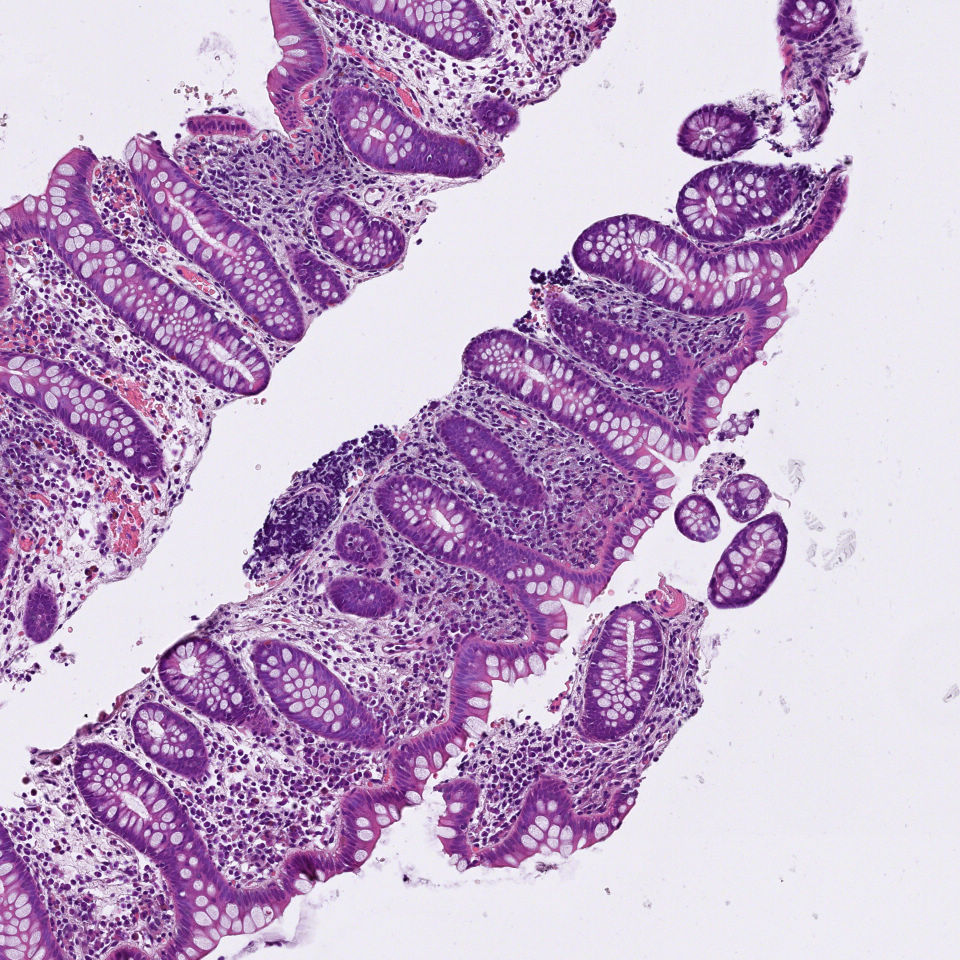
Colon biopsy, H&E, 10×.
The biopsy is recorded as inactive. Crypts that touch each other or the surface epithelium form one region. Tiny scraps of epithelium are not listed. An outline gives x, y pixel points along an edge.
Epithelium makes up about 45% of the tissue, in 26 regions, 8 cut by the border.
Epithelium:
187,122 188,130 198,137 248,139 257,134 257,130 253,124 243,118 231,115 208,114 192,117
269,0 281,58 267,77 267,90 283,129 297,140 305,129 300,92 325,70 326,46 304,0
332,0 465,62 483,57 492,44 490,24 474,0
336,96 333,110 344,142 379,171 451,179 481,171 482,156 471,143 421,127 384,96 353,87
474,106 474,113 479,123 493,134 507,134 515,127 519,119 513,107 503,100 489,98
705,105 684,121 678,143 688,154 719,164 684,185 676,213 683,228 696,239 724,244 778,221 795,203 801,183 793,171 780,166 724,163 754,145 756,128 748,115 730,105
778,24 782,33 801,43 820,37 833,24 837,15 834,0 787,0 782,6
0,213 0,313 12,298 8,257 13,247 39,239 132,333 211,386 244,397 267,388 271,366 258,345 141,261 102,224 92,203 98,160 91,148 68,153 42,194 30,194
846,175 839,172 831,179 803,231 778,241 707,253 671,228 636,214 600,220 578,237 574,260 592,276 685,316 746,316 742,344 715,364 695,367 652,336 604,321 564,298 548,303 556,334 589,363 657,390 687,387 689,409 683,426 627,402 572,361 512,330 492,329 467,346 464,363 474,377 580,434 630,476 641,495 613,524 597,564 580,570 505,539 458,496 427,479 399,475 379,486 375,503 397,532 426,555 503,585 518,598 531,635 519,643 472,640 462,647 451,675 447,718 394,753 387,785 360,789 343,800 334,848 298,852 265,885 236,888 214,865 184,808 153,774 105,743 80,747 73,775 85,803 105,827 157,866 175,906 176,925 166,944 152,952 123,946 105,959 202,959 225,936 266,928 294,897 318,882 361,868 403,809 421,804 428,779 467,749 475,735 472,722 488,720 492,682 512,684 541,675 562,650 568,615 561,600 584,605 602,594 668,509 675,476 658,455 676,463 690,461 710,444 712,431 717,431 718,441 734,442 754,427 757,408 741,418 733,412 721,423 724,399 743,371 764,358 765,345 786,321 784,281 834,228 848,196
135,138 126,156 128,175 155,225 265,332 298,342 307,328 304,312 265,242 178,165 154,132
294,250 289,263 301,289 323,307 331,308 342,303 348,294 339,276 307,250
318,202 313,213 315,232 335,258 364,272 384,270 402,258 406,241 393,223 372,216 345,195 329,194
0,351 2,393 45,411 141,477 163,471 155,436 114,391 68,362 20,348
0,502 0,575 5,572 10,561 12,552 13,529 8,512
439,423 438,430 446,447 487,490 525,509 538,507 544,501 545,493 537,479 488,428 460,414 446,416
686,496 674,512 677,528 692,541 701,543 711,541 721,529 721,519 715,505 702,494
749,474 733,478 718,494 729,515 746,524 724,551 709,583 710,601 723,610 758,600 775,581 787,554 789,532 777,513 763,512 770,491 764,481
38,585 29,593 26,601 23,626 31,639 42,643 54,633 60,611 52,591 44,585
160,658 160,680 175,699 209,719 260,737 270,734 272,725 250,684 229,653 204,635 189,635
256,646 254,672 288,719 321,737 359,749 380,746 384,735 380,724 322,662 277,639
329,587 329,596 340,611 364,619 385,617 398,605 393,589 368,578 341,577
340,530 335,539 335,549 342,559 361,566 376,566 382,563 383,550 371,530 358,523 349,523
636,602 610,614 589,658 581,724 585,737 595,742 613,742 634,729 660,679 665,652 661,627
139,707 131,728 136,742 148,757 190,779 200,778 208,771 210,759 203,738 190,721 156,702 146,702
0,819 0,959 72,959 59,947 41,891
638,793 626,786 615,794 602,812 580,816 573,809 564,783 556,778 545,779 527,795 513,832 501,844 474,853 468,843 469,823 480,794 468,780 450,780 438,785 436,790 445,807 438,818 438,826 452,833 440,834 438,838 444,852 461,872 479,866 515,869 544,849 572,854 605,841 621,827 635,805